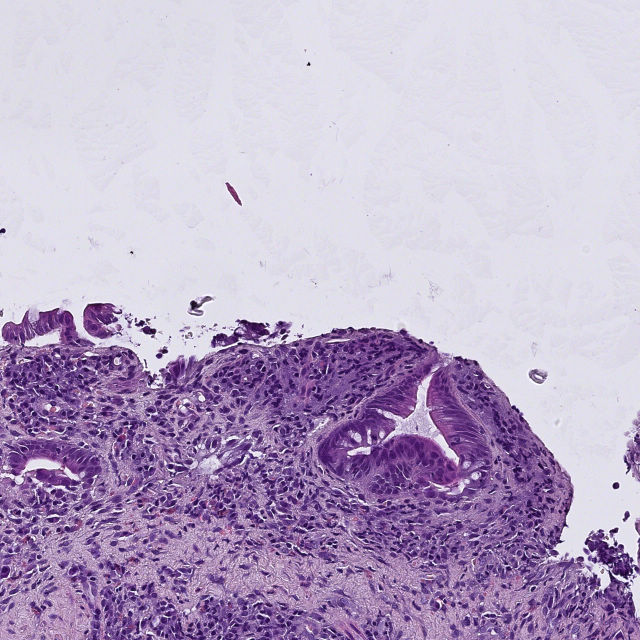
Colonic mucosa, H&E; the field is about 0.6 mm wide.
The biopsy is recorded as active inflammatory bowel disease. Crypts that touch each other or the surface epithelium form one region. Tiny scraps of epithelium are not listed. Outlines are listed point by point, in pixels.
Epithelium:
(93, 345) (91, 341) (78, 336) (72, 314) (58, 309) (28, 312) (18, 323) (6, 323) (1, 328) (0, 334) (5, 342) (14, 346) (24, 345) (25, 341) (54, 332) (60, 335) (59, 342) (63, 345)
(89, 305) (83, 313) (83, 326) (87, 333) (102, 340) (112, 337) (115, 334) (115, 324) (117, 322) (114, 308) (109, 303)
(191, 355) (187, 357) (183, 354) (178, 355) (169, 365) (161, 370) (165, 381) (173, 381) (190, 370) (196, 361)
(264, 327) (261, 324) (251, 323) (244, 319) (240, 322) (241, 326) (232, 336) (228, 337) (224, 334) (218, 334) (213, 338) (211, 344) (217, 347) (226, 346) (237, 342) (239, 339) (256, 341) (265, 333)
(493, 457) (439, 357) (402, 374) (318, 448) (328, 470) (382, 501) (463, 500) (488, 483); excluding (424, 384) (427, 385) (426, 404) (429, 410) (430, 418) (438, 429) (447, 447) (454, 453) (454, 457) (448, 456) (446, 451) (440, 445) (428, 438) (415, 434) (402, 434) (394, 437) (391, 436) (397, 426) (412, 414) (418, 403) (419, 390)
(9, 455) (12, 474) (25, 480) (84, 491) (99, 487) (104, 480) (102, 463) (97, 454) (68, 442) (23, 440) (13, 447)
Epithelium makes up about 15% of the tissue, in 6 regions, 1 cut by the border.